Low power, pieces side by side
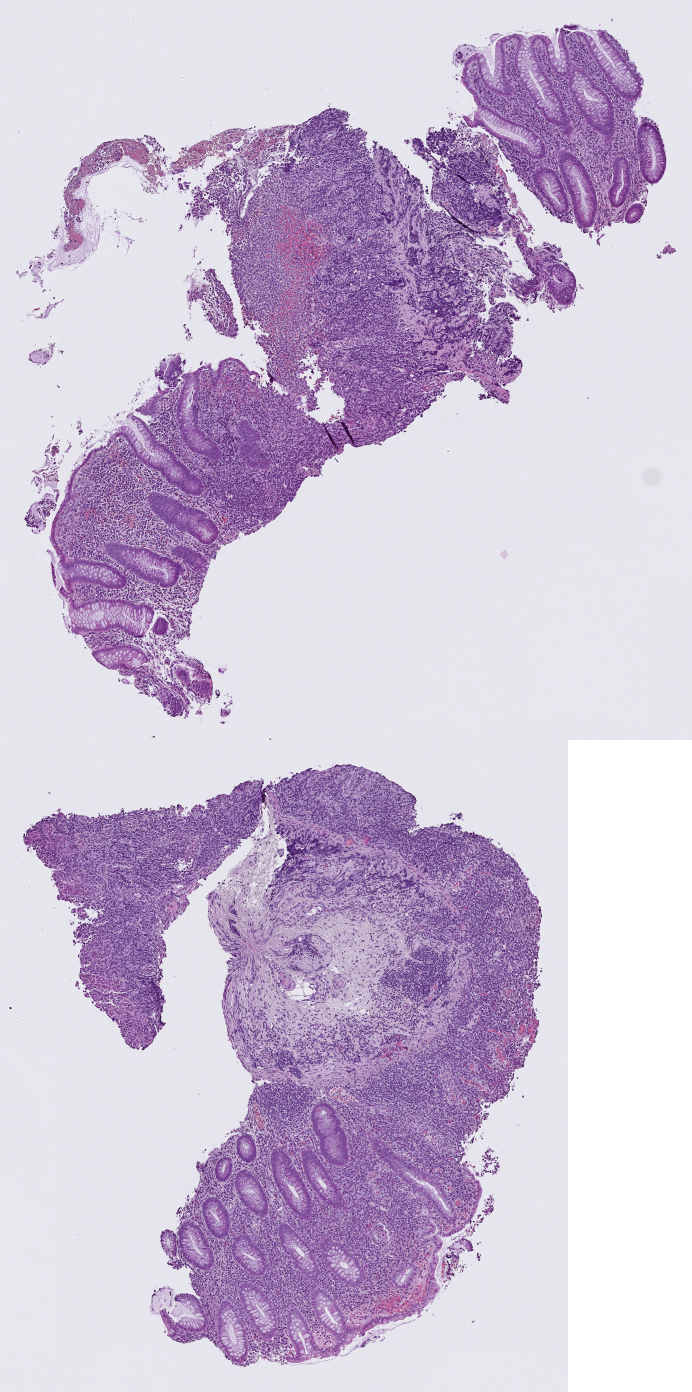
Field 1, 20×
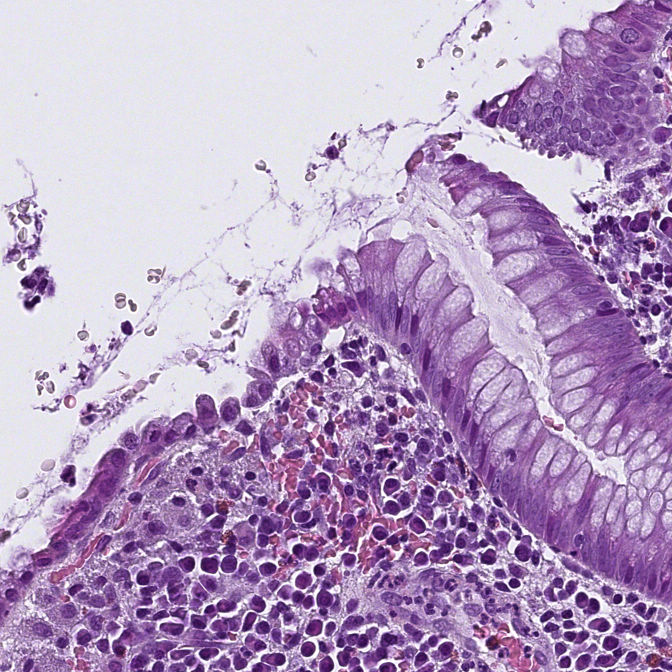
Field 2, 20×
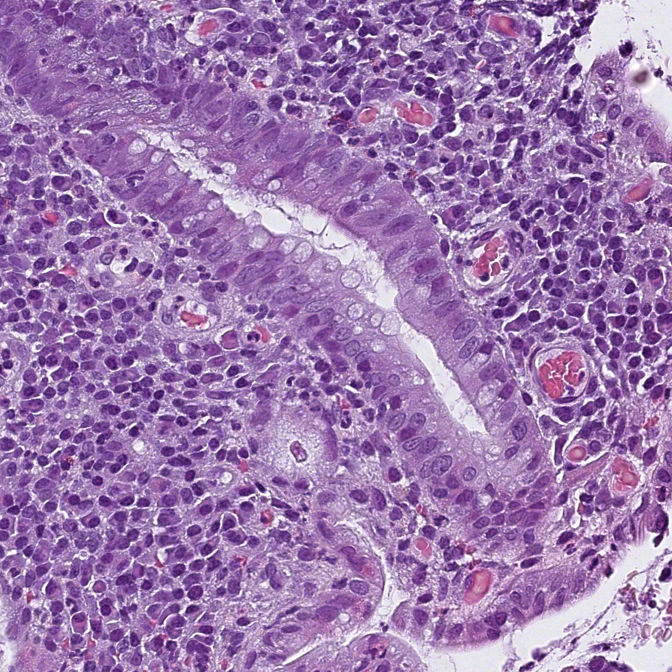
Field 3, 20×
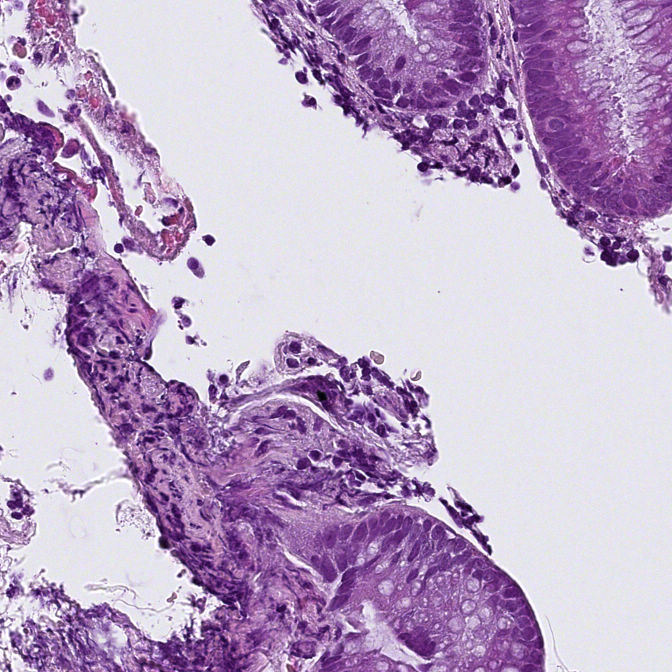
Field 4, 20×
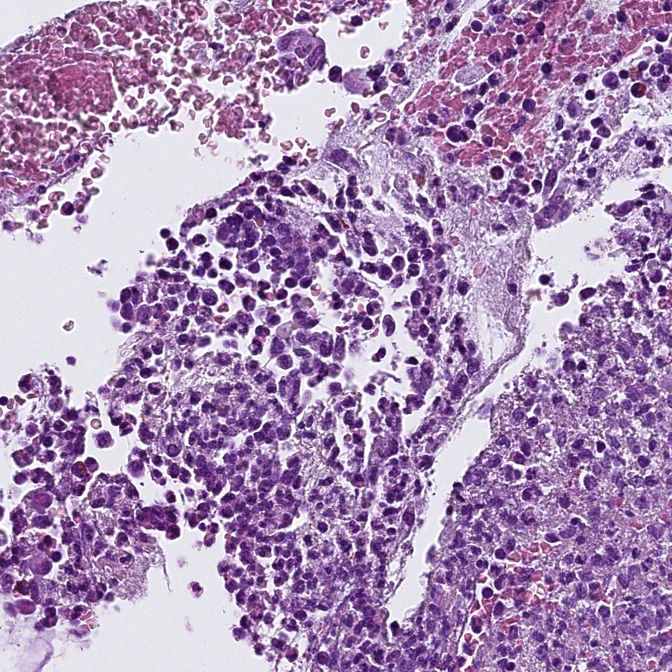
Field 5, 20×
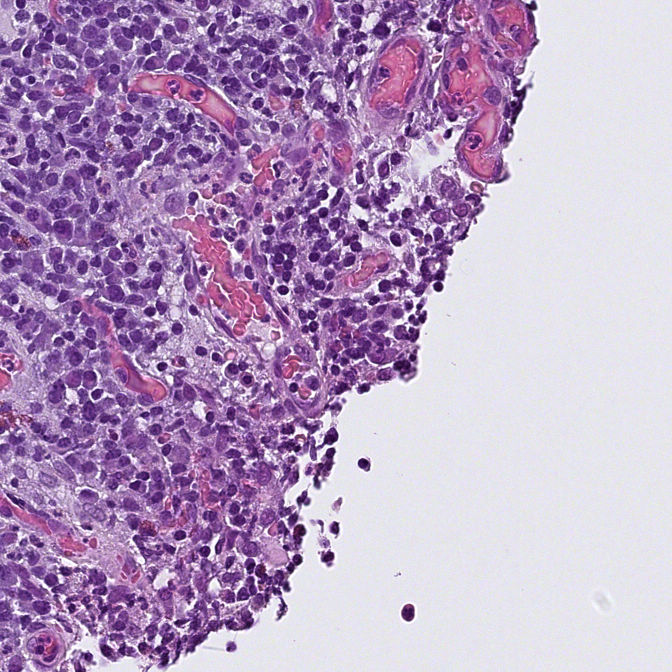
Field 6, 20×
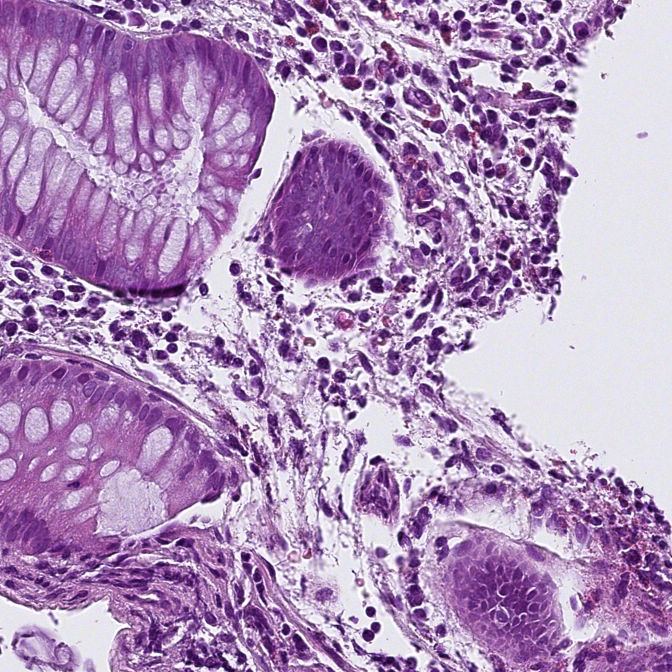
Endoscopic colon biopsy, H&E.
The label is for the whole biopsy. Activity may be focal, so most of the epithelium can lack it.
Colonic mucosa with active inflammation (intraepithelial neutrophils), in inflammatory bowel disease.